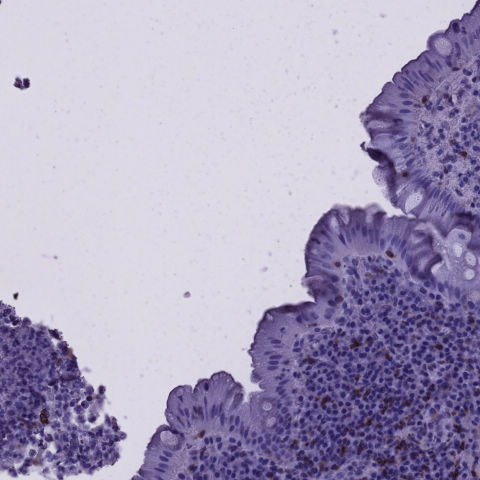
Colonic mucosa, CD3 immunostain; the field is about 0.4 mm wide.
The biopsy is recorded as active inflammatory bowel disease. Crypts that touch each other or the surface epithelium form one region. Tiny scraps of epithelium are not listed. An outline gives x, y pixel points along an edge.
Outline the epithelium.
479,0 447,29 431,35 426,50 367,111 373,156 387,196 400,212 389,216 372,206 341,206 328,212 313,229 304,253 306,283 314,300 271,309 253,338 252,377 259,389 246,397 239,383 221,371 173,390 165,422 150,439 144,463 132,479 175,479 187,459 189,438 202,430 237,438 276,460 293,455 293,342 307,326 327,322 337,313 342,301 341,260 348,253 391,256 416,279 479,318 479,214 433,180 433,167 417,134 422,104 433,95 433,84 479,53
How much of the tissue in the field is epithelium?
About 35%.